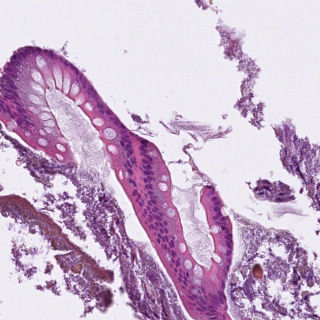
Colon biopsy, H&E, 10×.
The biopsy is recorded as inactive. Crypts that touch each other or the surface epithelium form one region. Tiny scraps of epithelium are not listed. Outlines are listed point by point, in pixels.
Epithelium:
(17, 50) (0, 77) (0, 121) (27, 145) (46, 155) (60, 173) (75, 181) (79, 167) (52, 111) (49, 95) (58, 92) (68, 99) (98, 134) (117, 180) (190, 316) (232, 319) (228, 282) (234, 253) (233, 226) (214, 184) (207, 180) (199, 194) (207, 234) (212, 240) (212, 256) (204, 265) (194, 257) (184, 235) (172, 194) (171, 173) (158, 147) (131, 131) (83, 72) (65, 57) (40, 46)
Epithelium makes up about 30% of the tissue, in 1 region, 1 cut by the border.